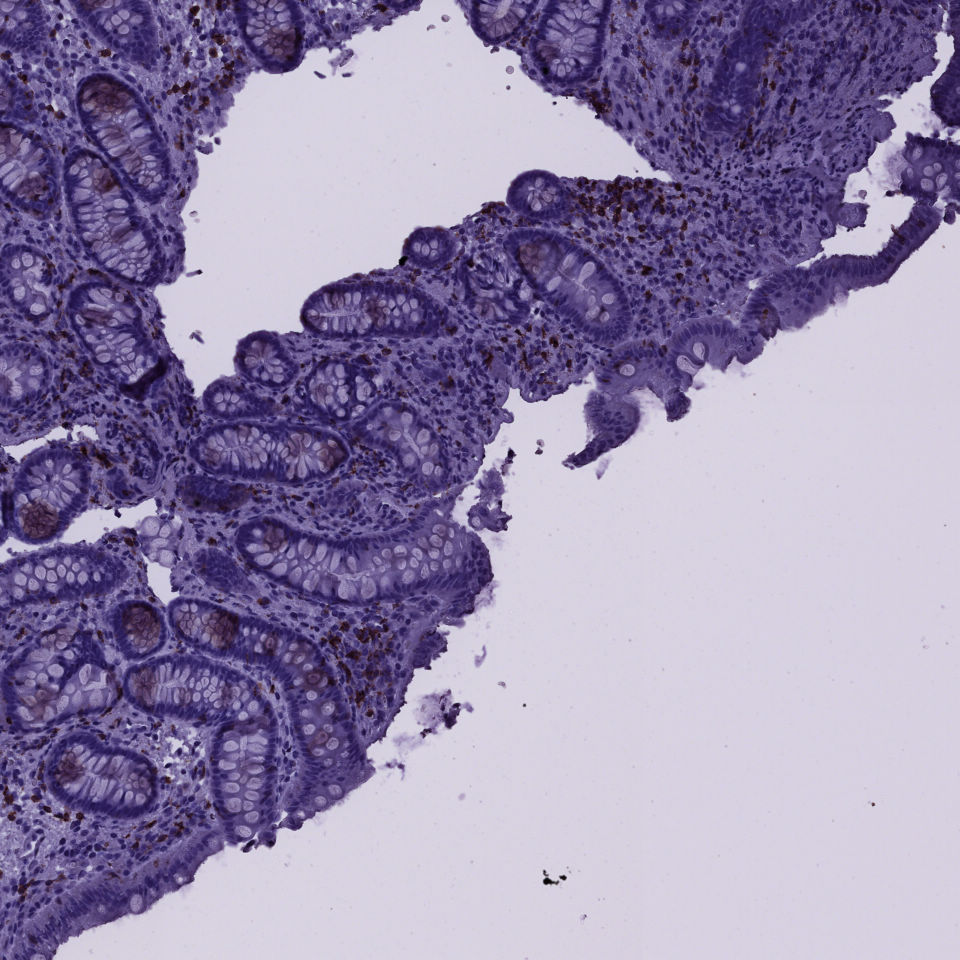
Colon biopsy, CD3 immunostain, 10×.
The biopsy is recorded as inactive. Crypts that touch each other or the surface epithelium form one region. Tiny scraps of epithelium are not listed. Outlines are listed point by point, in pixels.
Epithelium makes up about 50% of the tissue, in 26 regions, 15 cut by the border.
Epithelium:
(0, 67) (0, 192) (31, 217) (46, 219) (56, 207) (61, 178) (88, 258) (128, 285) (154, 289) (165, 274) (165, 257) (132, 195) (159, 203) (173, 188) (170, 149) (141, 96) (114, 76) (80, 80) (76, 112) (96, 150) (75, 148) (59, 171) (42, 137) (25, 126) (38, 113) (33, 93)
(0, 0) (0, 45) (34, 58) (47, 54) (50, 34) (46, 11) (40, 0)
(68, 0) (92, 33) (120, 56) (137, 64) (155, 59) (157, 27) (146, 0)
(232, 0) (240, 37) (252, 55) (272, 73) (293, 71) (303, 55) (303, 14) (297, 0)
(470, 23) (485, 42) (502, 44) (526, 29) (540, 0) (470, 0)
(549, 0) (530, 43) (533, 63) (551, 86) (590, 81) (603, 61) (613, 0)
(655, 37) (668, 44) (683, 40) (691, 31) (696, 15) (706, 0) (647, 0) (646, 11)
(829, 0) (747, 2) (745, 20) (721, 57) (719, 71) (707, 102) (704, 117) (709, 130) (732, 134) (743, 126) (754, 109) (757, 81) (768, 39) (784, 28) (805, 22)
(959, 0) (950, 0) (954, 52) (946, 71) (930, 88) (931, 109) (950, 128) (959, 127)
(8, 245) (0, 253) (0, 295) (9, 309) (30, 326) (51, 326) (63, 307) (60, 278) (54, 262) (30, 244)
(406, 240) (403, 254) (410, 263) (423, 269) (434, 270) (446, 266) (455, 254) (454, 240) (450, 234) (437, 227) (417, 229)
(959, 145) (922, 136) (909, 139) (886, 164) (893, 184) (917, 203) (894, 236) (873, 255) (833, 256) (808, 268) (784, 269) (754, 292) (741, 328) (711, 317) (682, 326) (664, 346) (646, 339) (624, 344) (633, 313) (621, 282) (587, 249) (559, 233) (538, 229) (515, 231) (491, 250) (465, 255) (457, 273) (464, 301) (476, 319) (491, 326) (521, 324) (543, 301) (592, 344) (618, 346) (601, 363) (585, 407) (593, 439) (566, 460) (581, 467) (634, 433) (641, 418) (641, 393) (651, 392) (663, 401) (669, 421) (680, 420) (691, 405) (686, 391) (707, 366) (748, 364) (779, 332) (802, 327) (851, 291) (888, 279) (941, 221) (953, 223) (959, 214)
(508, 190) (508, 200) (514, 210) (535, 221) (560, 221) (572, 213) (569, 191) (556, 177) (542, 170) (521, 174)
(0, 349) (0, 408) (18, 410) (28, 404) (36, 406) (45, 398) (51, 383) (48, 357) (35, 345) (10, 343)
(70, 296) (67, 316) (95, 365) (125, 395) (142, 397) (157, 390) (165, 368) (144, 332) (136, 297) (109, 282) (88, 281)
(176, 494) (190, 509) (226, 513) (252, 500) (247, 480) (291, 487) (322, 481) (345, 465) (348, 450) (337, 435) (311, 425) (257, 422) (272, 410) (272, 401) (220, 379) (205, 391) (202, 402) (221, 423) (207, 428) (190, 449) (207, 474) (186, 475)
(243, 339) (237, 347) (235, 363) (250, 381) (281, 389) (298, 376) (299, 363) (276, 333) (259, 331)
(288, 395) (288, 411) (340, 425) (391, 457) (415, 485) (429, 492) (450, 485) (453, 465) (444, 441) (414, 406) (384, 395) (377, 366) (327, 357)
(300, 311) (300, 324) (314, 337) (431, 337) (445, 323) (425, 293) (392, 281) (335, 282)
(81, 454) (53, 445) (29, 456) (12, 488) (0, 490) (0, 546) (11, 537) (28, 543) (52, 540) (70, 525) (90, 489) (91, 468)
(511, 516) (502, 508) (505, 488) (493, 467) (476, 483) (478, 501) (466, 526) (454, 518) (460, 485) (422, 502) (395, 532) (334, 540) (264, 516) (244, 524) (235, 545) (248, 568) (290, 591) (365, 607) (403, 593) (481, 592) (491, 580) (491, 562) (478, 533) (506, 531)
(312, 640) (291, 627) (188, 595) (176, 598) (167, 610) (179, 639) (219, 658) (261, 665) (280, 684) (301, 761) (297, 779) (279, 805) (274, 764) (278, 727) (270, 701) (252, 678) (223, 665) (177, 653) (151, 659) (165, 645) (167, 634) (151, 605) (128, 600) (112, 612) (111, 625) (122, 653) (144, 661) (131, 666) (121, 682) (91, 636) (70, 619) (36, 635) (0, 678) (3, 712) (11, 728) (28, 733) (36, 725) (53, 727) (101, 715) (120, 699) (148, 715) (209, 727) (210, 790) (219, 824) (150, 862) (131, 879) (103, 876) (61, 896) (31, 922) (28, 950) (11, 959) (53, 959) (63, 943) (84, 930) (144, 914) (165, 895) (190, 883) (221, 850) (266, 845) (276, 836) (299, 833) (379, 778) (380, 768) (363, 750) (335, 673)
(127, 566) (84, 540) (16, 551) (13, 559) (0, 564) (0, 628) (21, 607) (113, 593) (128, 578)
(150, 515) (139, 522) (137, 541) (152, 561) (164, 568) (173, 568) (183, 554) (184, 529) (165, 514)
(193, 555) (191, 565) (203, 584) (224, 596) (256, 598) (261, 595) (260, 588) (241, 571) (234, 559) (211, 547) (202, 547)
(54, 748) (45, 767) (46, 782) (68, 809) (130, 821) (150, 813) (157, 804) (159, 775) (144, 756) (108, 746) (83, 732) (67, 736)